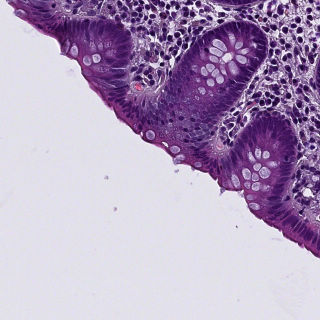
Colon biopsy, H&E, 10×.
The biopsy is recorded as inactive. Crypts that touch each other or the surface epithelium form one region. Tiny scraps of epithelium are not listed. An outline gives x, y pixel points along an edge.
Epithelium makes up about 55% of the tissue, in 1 region, 1 cut by the border.
Epithelium:
(8, 0) (19, 18) (53, 38) (62, 53) (78, 63) (91, 88) (144, 142) (161, 148) (174, 162) (207, 174) (221, 188) (240, 193) (256, 217) (319, 258) (319, 224) (302, 215) (290, 195) (298, 149) (291, 124) (267, 113) (229, 149) (217, 148) (221, 119) (241, 98) (268, 53) (266, 36) (257, 26) (236, 20) (208, 31) (166, 83) (151, 91) (131, 83) (133, 42) (122, 25) (68, 16) (58, 0)